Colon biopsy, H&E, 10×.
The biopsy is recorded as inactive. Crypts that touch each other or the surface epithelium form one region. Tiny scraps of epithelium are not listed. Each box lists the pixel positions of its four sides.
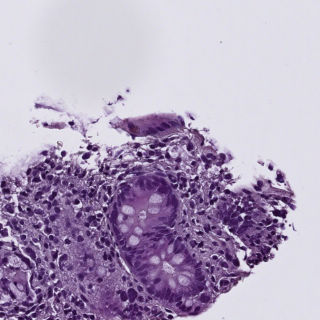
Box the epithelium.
left=113, top=114, right=184, bottom=138
left=0, top=240, right=32, bottom=297
left=109, top=175, right=211, bottom=317
left=214, top=193, right=255, bottom=236
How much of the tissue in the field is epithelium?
About 25%.